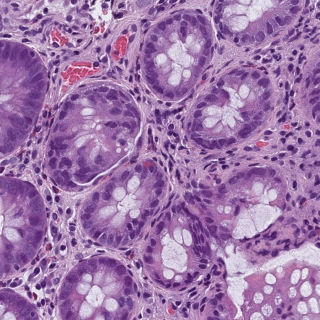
Colon biopsy, H&E, 10×.
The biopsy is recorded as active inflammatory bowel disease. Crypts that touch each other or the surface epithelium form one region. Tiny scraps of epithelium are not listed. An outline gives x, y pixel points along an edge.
Epithelium makes up about 55% of the tissue, in 11 regions, 7 cut by the border.
Epithelium:
8,40 0,40 0,158 25,142 50,86 40,57
92,82 62,105 46,164 53,182 67,192 108,176 85,200 79,216 93,240 120,249 141,239 165,199 168,181 151,160 123,164 143,140 144,116 123,89
191,10 181,10 163,19 144,41 143,76 150,88 166,100 175,101 192,94 214,52 215,38 209,21
267,76 246,67 225,72 196,101 189,114 186,132 191,142 207,151 220,151 242,143 264,128 276,104 276,93
214,20 230,42 241,47 258,47 278,37 295,21 304,0 216,0
319,48 297,81 298,104 303,113 319,126
0,176 0,279 29,263 48,227 38,190 30,183
284,174 273,166 246,167 215,188 189,192 169,206 143,248 143,265 152,280 166,290 182,291 227,256 229,248 234,250 271,228 292,200
0,291 0,319 40,319 35,307 29,301 13,291
65,278 58,296 62,319 131,319 138,304 138,288 130,271 121,262 110,257 93,257 81,262
319,268 292,259 245,278 239,304 222,290 206,302 202,319 319,319